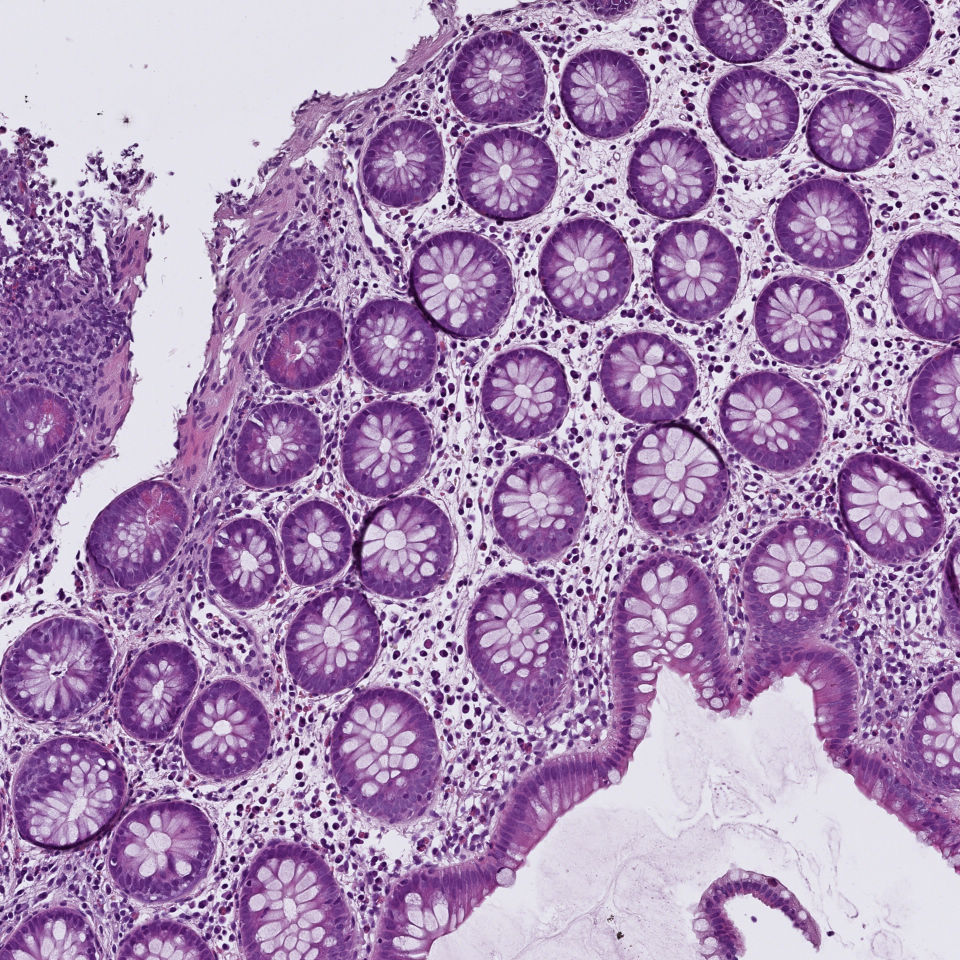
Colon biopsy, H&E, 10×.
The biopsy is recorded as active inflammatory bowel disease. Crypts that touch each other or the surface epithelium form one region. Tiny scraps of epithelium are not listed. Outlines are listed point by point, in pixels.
Epithelium:
(428, 122) (396, 120) (370, 142) (361, 176) (380, 203) (396, 208) (416, 205) (442, 181) (447, 159) (440, 135)
(476, 37) (463, 47) (449, 76) (454, 104) (479, 124) (527, 121) (540, 111) (548, 90) (535, 49) (513, 31)
(585, 50) (567, 64) (560, 82) (560, 97) (568, 118) (580, 132) (596, 140) (611, 141) (629, 132) (645, 116) (648, 86) (638, 64) (625, 54) (608, 49)
(584, 0) (589, 12) (608, 22) (625, 16) (637, 4) (638, 0)
(664, 127) (636, 146) (628, 166) (630, 195) (653, 216) (671, 221) (688, 218) (705, 207) (713, 196) (718, 173) (705, 144) (683, 128)
(700, 0) (693, 25) (701, 43) (722, 60) (745, 65) (712, 88) (711, 127) (735, 156) (752, 161) (773, 156) (793, 139) (800, 107) (784, 81) (752, 64) (783, 44) (788, 33) (785, 17) (764, 0)
(835, 91) (824, 98) (809, 117) (807, 145) (818, 161) (836, 171) (867, 170) (890, 150) (894, 140) (892, 112) (870, 92)
(829, 18) (833, 46) (857, 66) (885, 75) (916, 61) (928, 47) (933, 28) (919, 0) (843, 0)
(313, 253) (302, 247) (276, 250) (264, 264) (261, 284) (264, 295) (273, 302) (289, 301) (304, 295) (315, 282) (319, 270)
(495, 245) (458, 230) (425, 242) (408, 272) (413, 302) (373, 300) (352, 323) (350, 350) (362, 376) (389, 392) (411, 392) (435, 369) (438, 333) (461, 340) (490, 333) (515, 295) (510, 264)
(516, 128) (496, 129) (476, 137) (462, 151) (457, 164) (457, 185) (463, 199) (481, 215) (500, 223) (541, 213) (558, 186) (559, 166) (548, 144)
(582, 217) (561, 225) (547, 240) (539, 259) (538, 278) (560, 314) (592, 323) (627, 296) (634, 268) (616, 229) (605, 221)
(688, 220) (671, 226) (658, 239) (652, 256) (652, 283) (671, 311) (699, 322) (731, 304) (742, 269) (735, 249) (720, 230)
(782, 199) (774, 219) (783, 251) (818, 270) (837, 270) (855, 263) (867, 249) (872, 234) (870, 218) (857, 194) (830, 178) (811, 179)
(920, 232) (905, 240) (891, 261) (888, 294) (910, 331) (945, 341) (959, 335) (959, 243)
(334, 311) (304, 311) (278, 328) (263, 358) (263, 368) (273, 381) (293, 390) (307, 390) (334, 376) (345, 352) (344, 325)
(517, 347) (488, 367) (481, 403) (485, 417) (500, 432) (527, 441) (546, 436) (558, 425) (571, 393) (556, 358) (534, 347)
(634, 331) (617, 338) (603, 355) (600, 383) (614, 410) (651, 425) (636, 441) (626, 465) (624, 487) (633, 517) (649, 533) (679, 536) (701, 529) (720, 512) (730, 472) (703, 433) (676, 420) (690, 405) (698, 383) (689, 355) (664, 335)
(747, 374) (720, 402) (724, 434) (744, 457) (780, 474) (804, 466) (820, 445) (824, 432) (820, 406) (808, 390) (784, 374) (767, 370)
(773, 281) (760, 295) (754, 312) (756, 333) (765, 348) (781, 360) (802, 367) (834, 358) (850, 334) (848, 313) (840, 297) (828, 284) (801, 275)
(959, 346) (925, 363) (909, 400) (909, 417) (922, 439) (949, 453) (959, 453)
(9, 488) (0, 488) (0, 580) (23, 559) (36, 531) (30, 504)
(66, 400) (41, 387) (24, 387) (0, 396) (0, 473) (34, 472) (64, 450) (77, 422)
(166, 481) (143, 481) (123, 492) (92, 525) (86, 541) (90, 568) (110, 590) (127, 591) (147, 582) (180, 545) (190, 510)
(455, 536) (450, 520) (438, 505) (419, 496) (399, 497) (379, 505) (364, 518) (355, 539) (343, 513) (323, 500) (312, 499) (284, 521) (283, 559) (273, 533) (263, 522) (241, 518) (216, 537) (209, 575) (224, 599) (249, 610) (271, 596) (283, 564) (294, 582) (309, 587) (333, 578) (352, 559) (368, 588) (408, 600) (445, 584) (452, 570)
(306, 408) (290, 402) (275, 402) (260, 409) (245, 424) (235, 459) (247, 483) (262, 489) (283, 486) (301, 479) (312, 469) (320, 455) (323, 435) (317, 418)
(407, 403) (376, 402) (366, 407) (346, 431) (341, 444) (341, 468) (360, 494) (376, 499) (404, 490) (420, 478) (429, 463) (430, 429) (421, 414)
(530, 454) (504, 472) (491, 499) (492, 518) (513, 552) (541, 562) (560, 555) (575, 540) (586, 514) (586, 493) (565, 462)
(856, 455) (838, 476) (839, 513) (850, 538) (883, 564) (914, 561) (944, 529) (937, 496) (909, 468) (879, 455); excluding (880, 491) (885, 487) (893, 487) (900, 494) (909, 493) (916, 499) (916, 501) (913, 503) (903, 502) (898, 507) (891, 508) (884, 505) (880, 501)
(97, 625) (51, 617) (13, 645) (4, 657) (2, 683) (20, 713) (37, 722) (66, 720) (93, 706) (112, 673) (112, 648)
(356, 590) (338, 588) (309, 601) (288, 628) (285, 656) (289, 672) (314, 696) (354, 685) (378, 653) (379, 620) (367, 598)
(959, 672) (926, 695) (902, 760) (891, 765) (854, 740) (857, 671) (843, 653) (819, 642) (849, 580) (849, 551) (831, 526) (791, 519) (750, 553) (743, 576) (749, 638) (740, 681) (703, 572) (679, 555) (651, 557) (632, 573) (613, 606) (614, 710) (606, 737) (592, 750) (563, 754) (532, 771) (511, 796) (481, 857) (433, 865) (399, 882) (371, 959) (426, 959) (437, 940) (498, 888) (515, 882) (528, 855) (561, 817) (621, 783) (646, 736) (664, 669) (686, 677) (702, 705) (731, 714) (796, 675) (812, 690) (817, 736) (831, 762) (959, 874) (959, 819) (941, 810) (937, 799) (959, 790) (959, 732) (953, 725) (959, 716)
(510, 573) (480, 590) (467, 621) (467, 654) (482, 682) (515, 716) (548, 720) (569, 679) (565, 625) (543, 584)
(959, 538) (949, 550) (944, 564) (941, 612) (950, 631) (959, 639)
(91, 739) (64, 736) (48, 741) (21, 763) (14, 780) (17, 829) (23, 839) (47, 853) (72, 853) (107, 835) (121, 815) (126, 772) (115, 755)
(176, 642) (154, 645) (145, 651) (124, 683) (119, 704) (121, 722) (138, 739) (165, 739) (194, 692) (199, 678) (197, 662) (187, 648)
(222, 679) (209, 687) (188, 713) (183, 750) (199, 774) (231, 781) (265, 761) (272, 731) (256, 696) (242, 684)
(369, 689) (336, 721) (328, 740) (331, 773) (367, 815) (390, 825) (417, 821) (436, 798) (442, 771) (435, 725) (408, 693)
(188, 802) (145, 804) (115, 834) (109, 872) (122, 890) (143, 903) (175, 902) (207, 876) (217, 843) (207, 817)
(261, 852) (242, 875) (245, 958) (356, 959) (357, 926) (326, 862) (293, 843)
(693, 912) (692, 929) (704, 959) (739, 959) (744, 946) (725, 907) (736, 897) (750, 895) (780, 911) (813, 943) (821, 939) (816, 922) (795, 894) (772, 876) (753, 870) (727, 872) (704, 892)
(98, 950) (82, 913) (52, 908) (26, 920) (0, 950) (0, 959) (98, 959)
(117, 959) (216, 959) (196, 932) (171, 920) (156, 920) (137, 928) (124, 941)
Epithelium makes up about 50% of the tissue, in 43 regions, 13 cut by the border.